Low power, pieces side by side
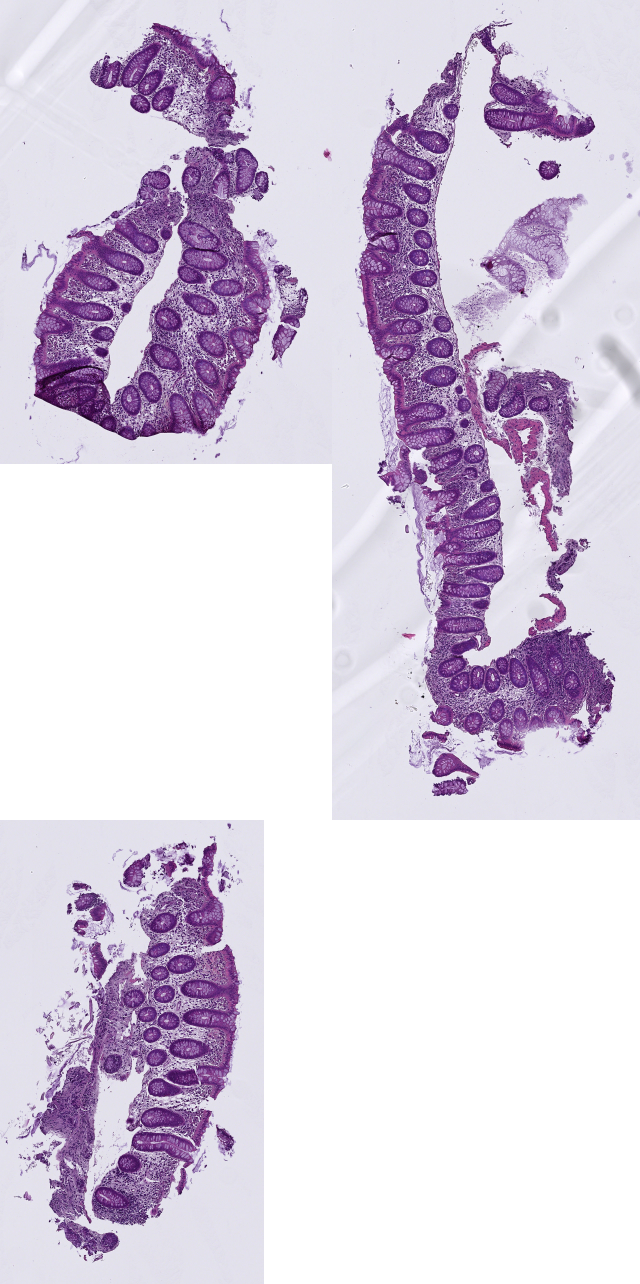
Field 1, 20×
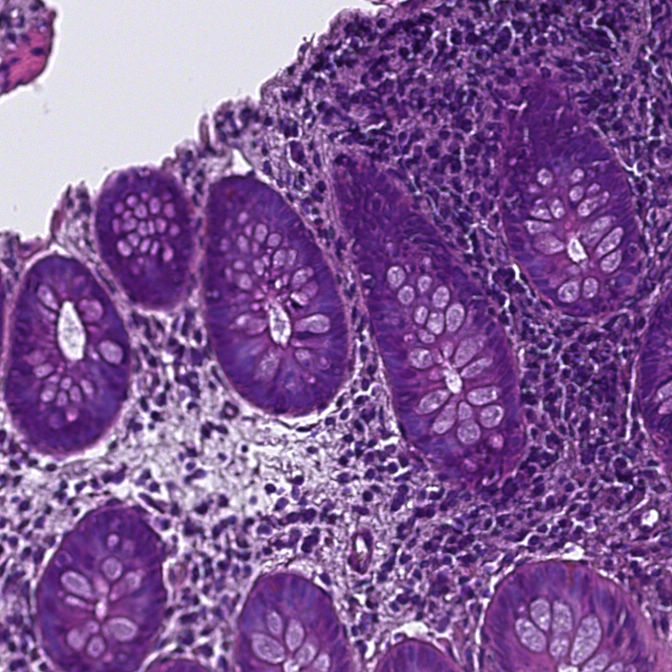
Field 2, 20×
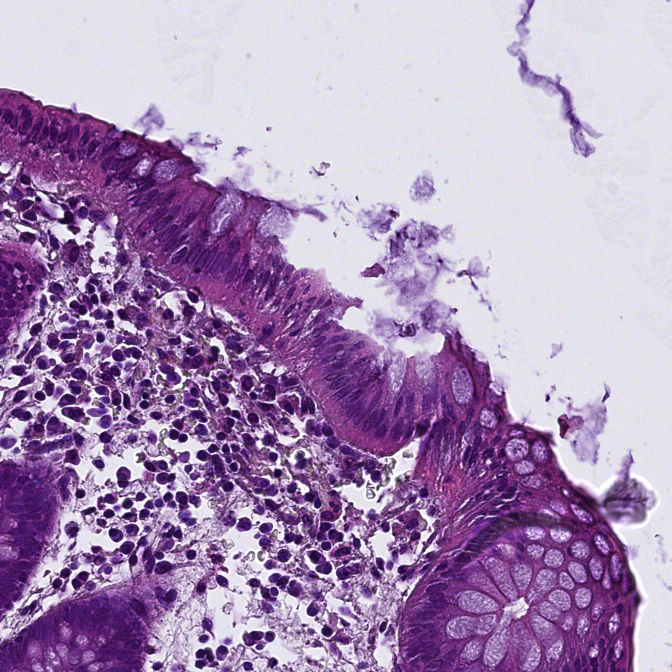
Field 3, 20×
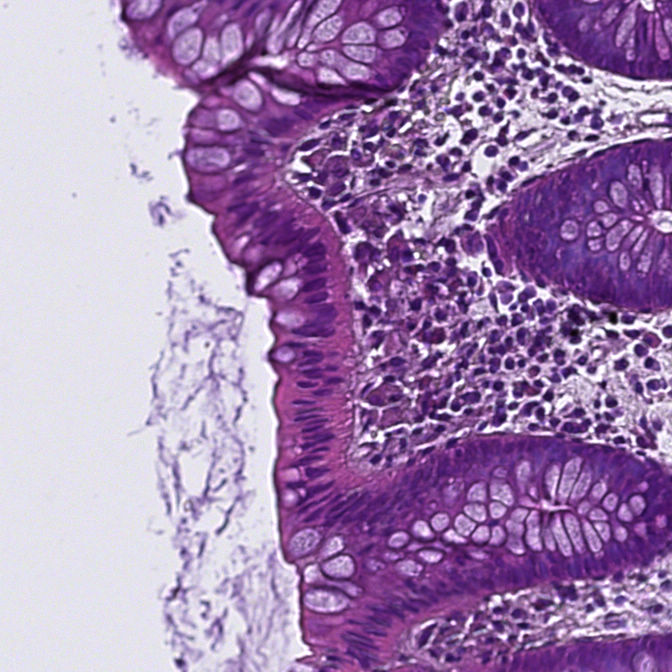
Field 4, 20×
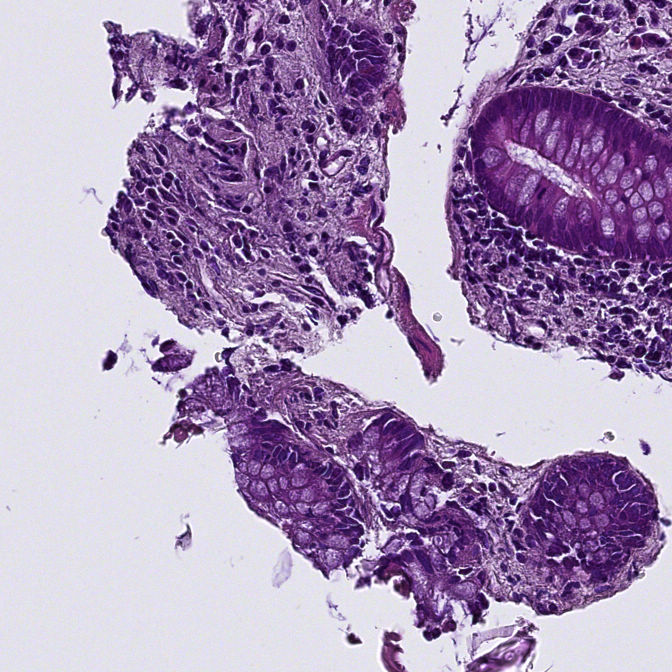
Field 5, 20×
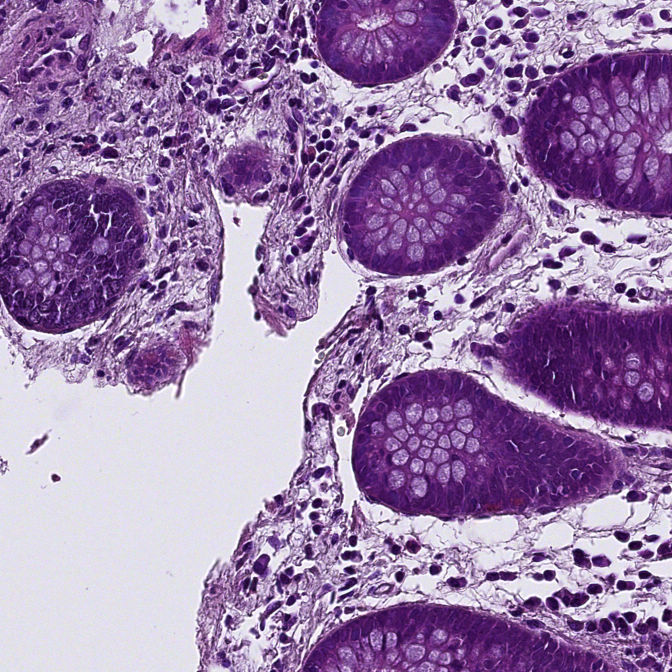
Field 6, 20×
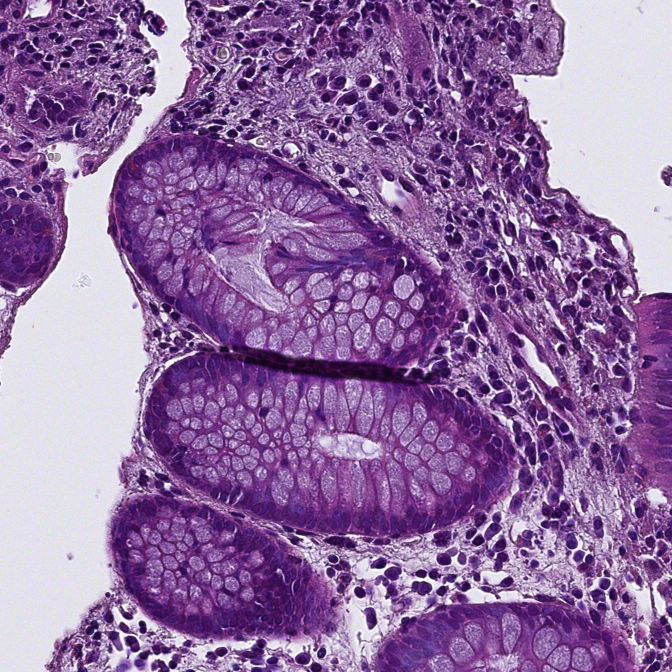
Endoscopic colon biopsy, H&E.
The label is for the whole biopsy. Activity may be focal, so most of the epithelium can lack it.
Inactive: the epithelium is free of neutrophils.